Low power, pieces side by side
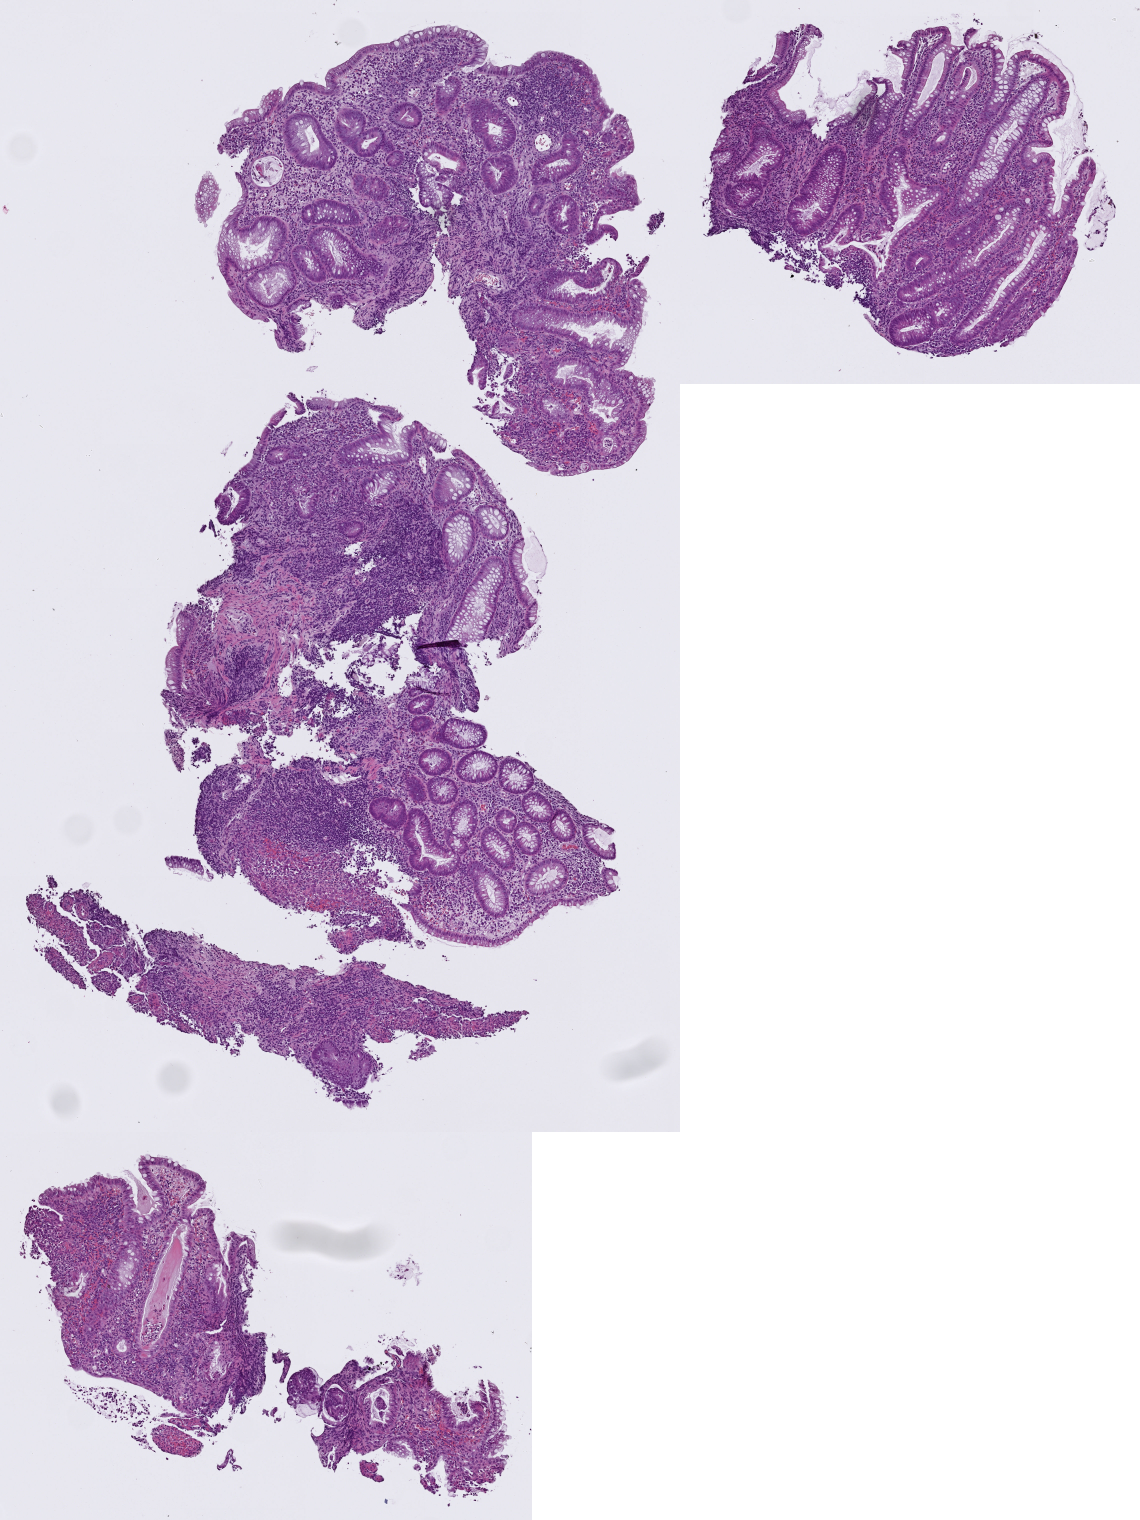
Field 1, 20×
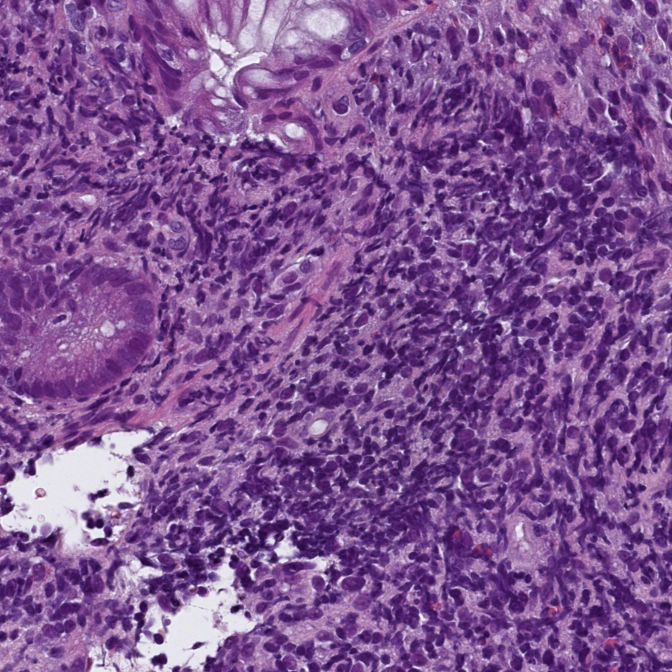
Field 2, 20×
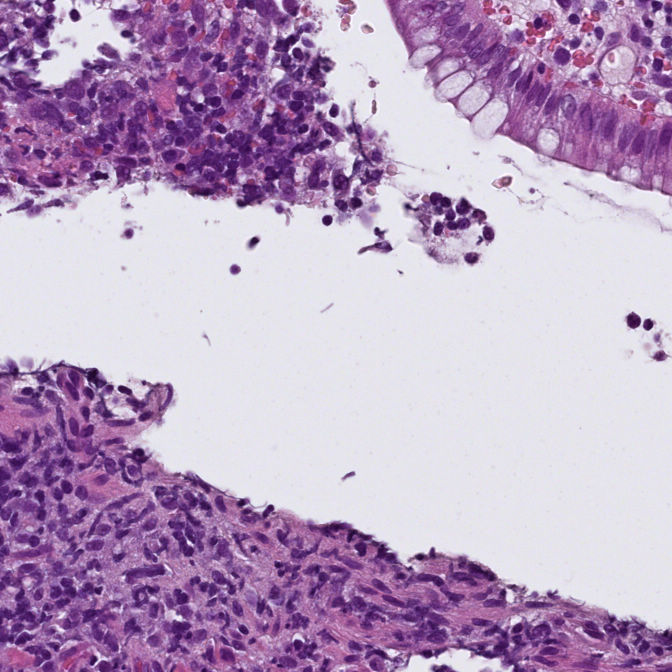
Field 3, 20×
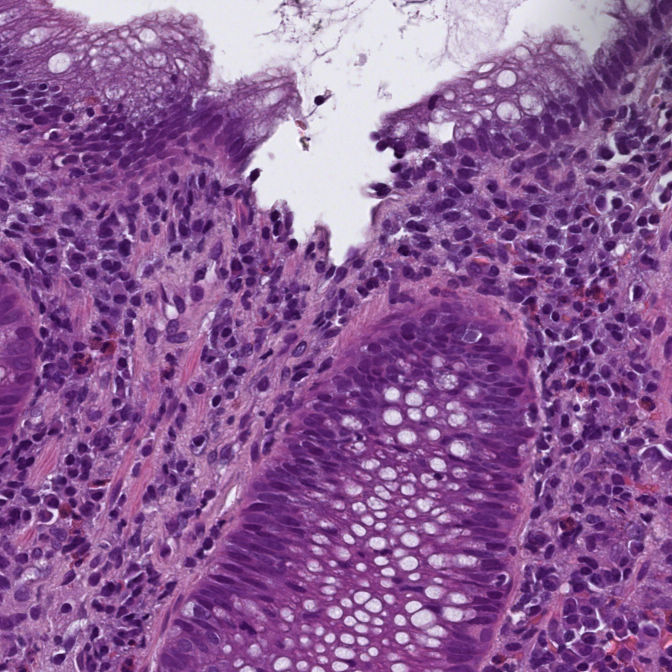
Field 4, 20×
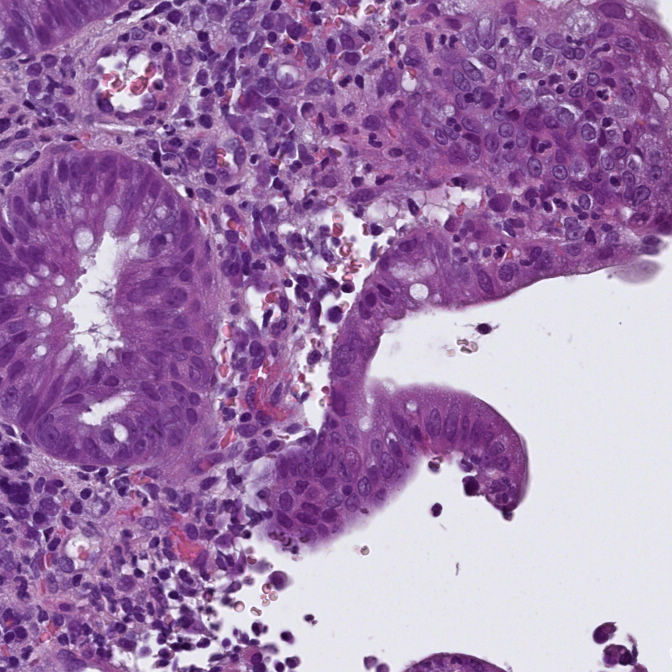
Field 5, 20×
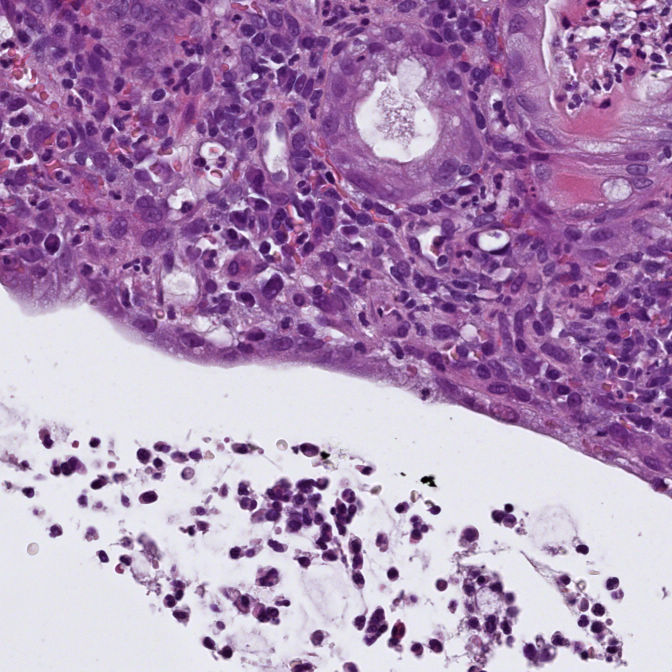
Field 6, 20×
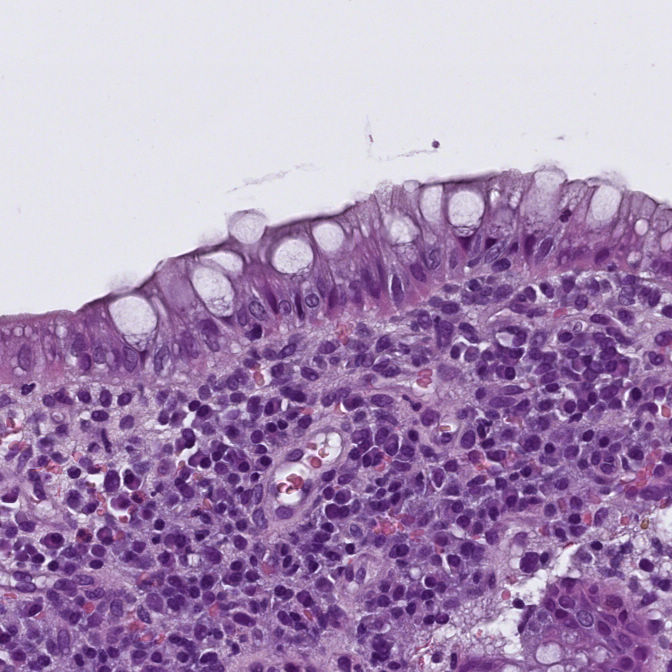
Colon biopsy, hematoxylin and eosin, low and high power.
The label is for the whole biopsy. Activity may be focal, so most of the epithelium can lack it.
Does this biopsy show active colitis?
Inflammatory bowel disease, active.